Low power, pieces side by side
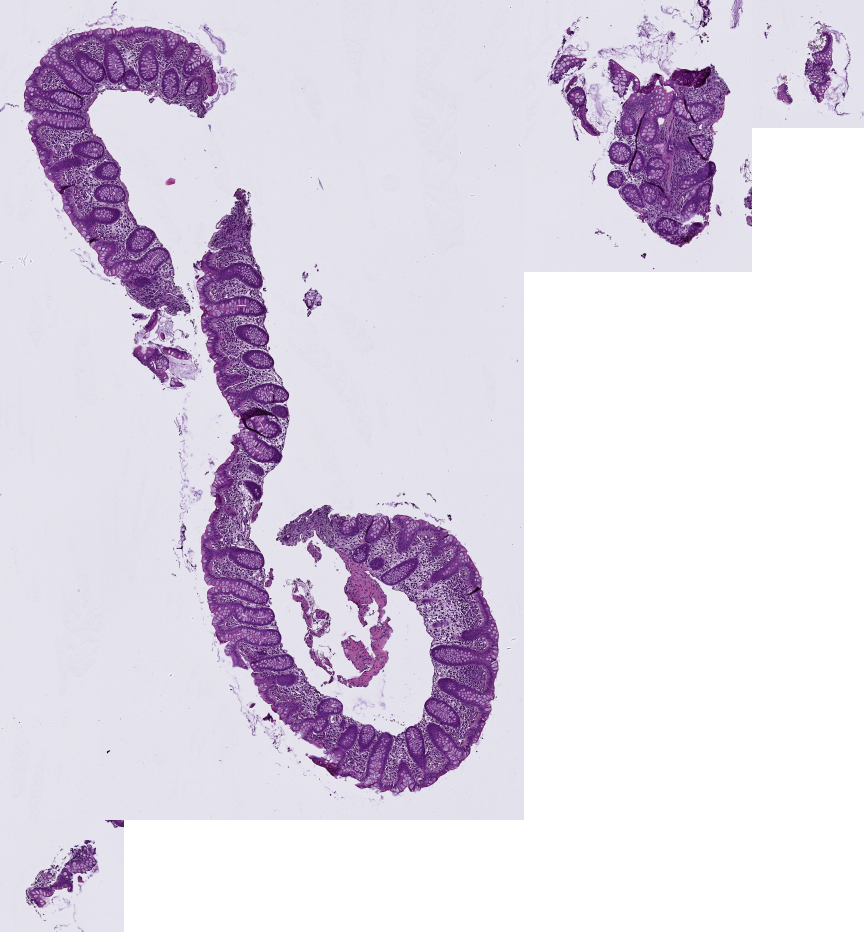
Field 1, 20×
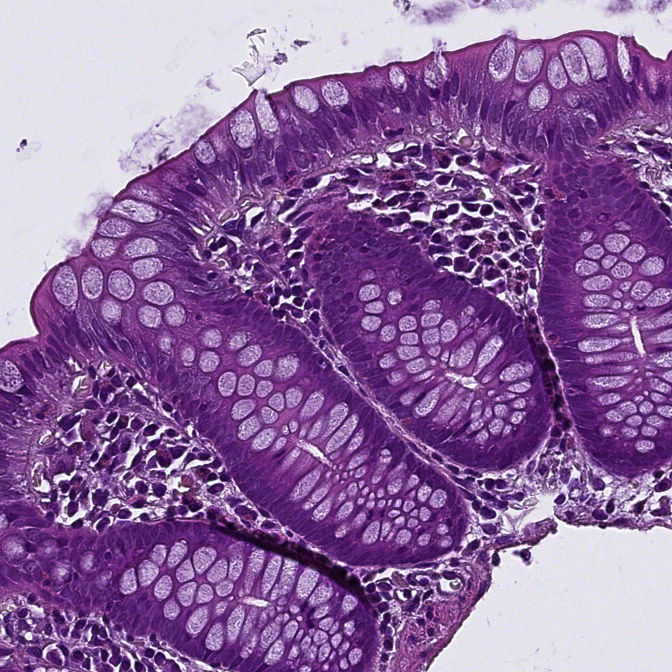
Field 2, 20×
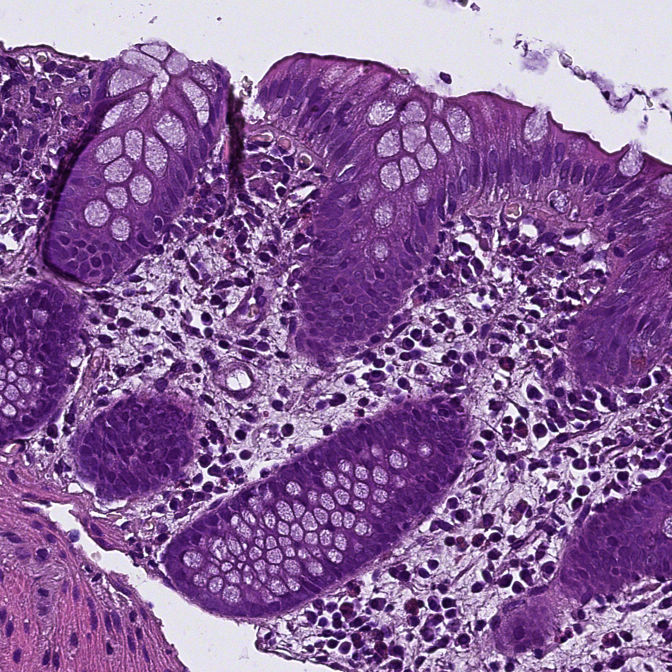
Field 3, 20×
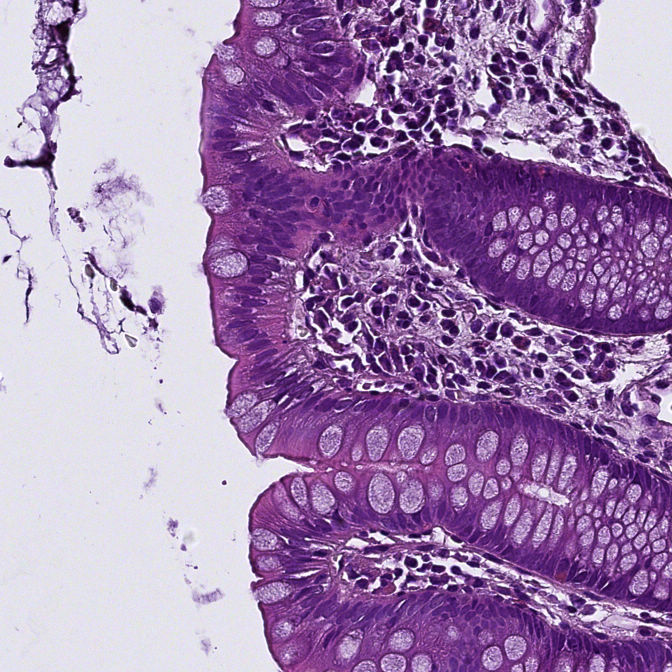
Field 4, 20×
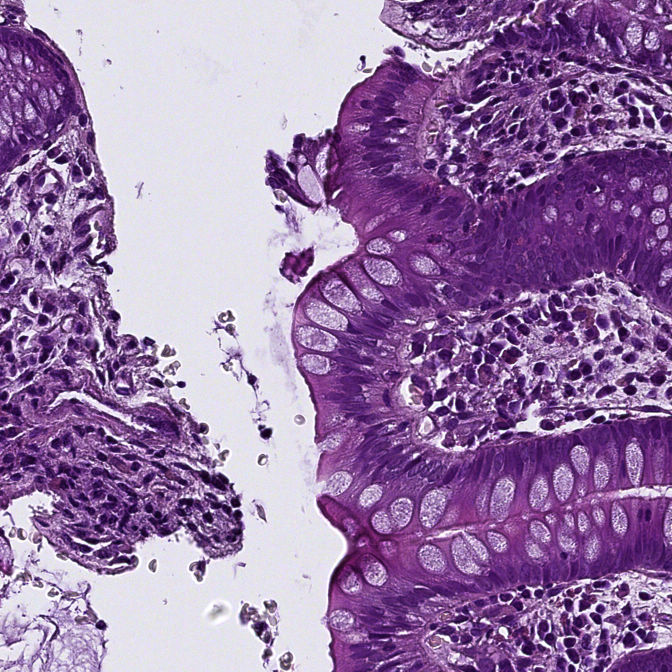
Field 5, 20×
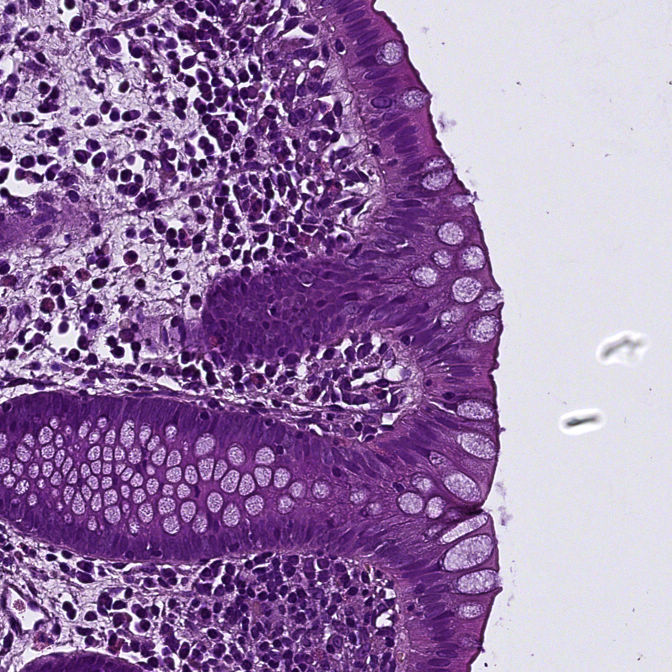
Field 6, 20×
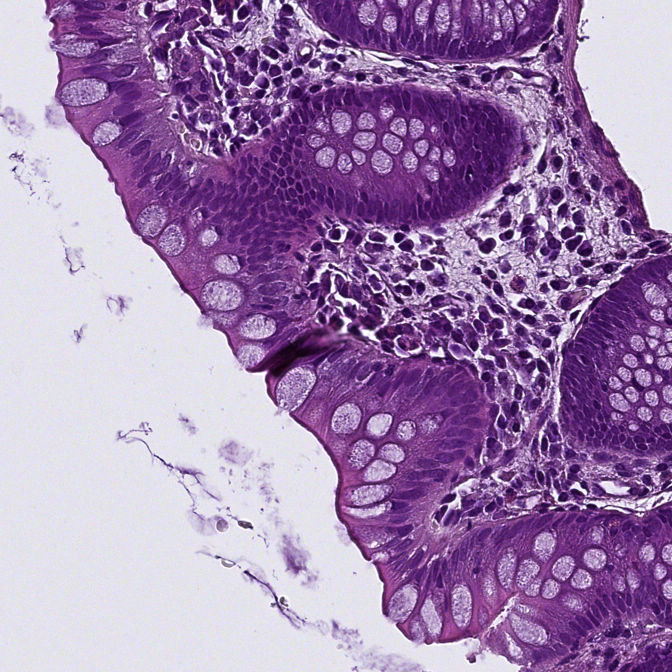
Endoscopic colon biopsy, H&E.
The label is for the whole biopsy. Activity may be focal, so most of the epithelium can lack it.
Inactive: the epithelium is free of neutrophils.